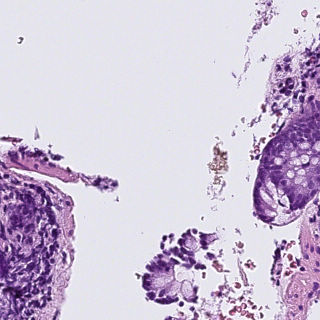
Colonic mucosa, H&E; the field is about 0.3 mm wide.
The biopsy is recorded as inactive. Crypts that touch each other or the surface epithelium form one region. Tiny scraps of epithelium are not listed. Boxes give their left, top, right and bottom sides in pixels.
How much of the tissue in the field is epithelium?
About 25%.
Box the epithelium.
left=253, top=102, right=319, bottom=228
left=141, top=228, right=220, bottom=305